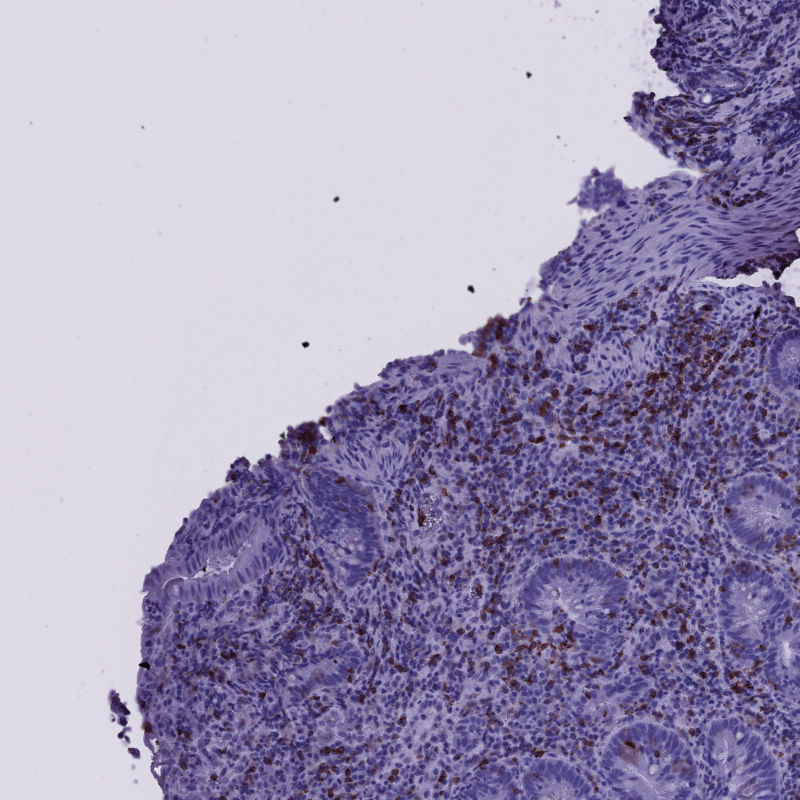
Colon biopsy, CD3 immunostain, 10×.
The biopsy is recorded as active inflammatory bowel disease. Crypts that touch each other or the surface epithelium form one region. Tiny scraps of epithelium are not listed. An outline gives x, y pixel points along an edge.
Epithelium:
799,329 789,330 778,337 768,355 767,375 780,390 799,388
278,502 257,505 220,532 205,533 191,526 177,533 164,561 143,583 144,663 150,660 170,614 177,608 216,605 279,563 286,537
318,467 305,478 317,550 331,578 351,588 372,572 382,548 377,498 345,475
729,490 724,515 741,543 762,554 799,549 799,498 790,488 775,479 755,475
542,564 520,595 530,626 552,642 572,642 594,657 613,652 628,592 624,577 596,560 564,558
736,563 719,585 719,621 730,652 772,688 799,699 799,604 767,572
360,651 350,642 334,642 296,665 284,668 278,676 279,692 285,699 298,702 321,688 349,682 362,664
520,792 509,770 490,764 474,775 456,799 519,799
523,778 528,799 601,799 576,770 561,760 536,763
648,684 641,677 628,676 594,688 578,700 565,719 569,723 606,723 620,716
611,739 600,763 619,799 689,799 697,784 697,767 677,735 639,723
714,722 705,738 704,756 718,782 731,792 731,799 780,799 778,766 760,738 736,718
Epithelium makes up about 15% of the tissue, in 12 regions, 7 cut by the border.